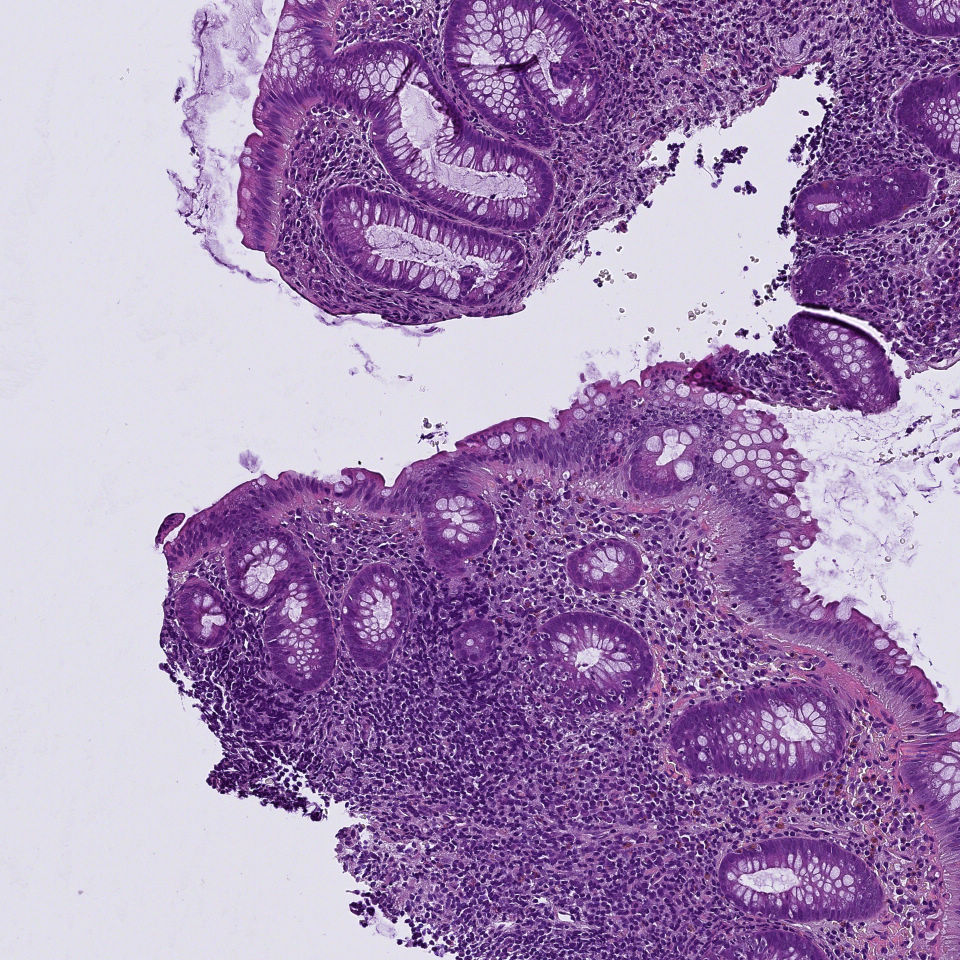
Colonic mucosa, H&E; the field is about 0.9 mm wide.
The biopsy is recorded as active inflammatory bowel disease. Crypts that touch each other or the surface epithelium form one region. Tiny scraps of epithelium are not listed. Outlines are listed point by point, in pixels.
Epithelium:
286,0 258,82 255,130 238,159 236,226 244,246 271,251 286,145 312,105 333,106 370,123 380,159 404,190 475,224 389,193 337,188 324,203 322,226 338,257 384,288 463,309 495,302 527,260 518,242 484,229 523,231 544,218 555,191 547,163 475,130 412,46 368,41 336,52 331,18 341,0; excluding 394,251 406,241 406,235 411,235 419,241 442,246 463,259 482,260 491,265 491,270 487,273 478,265 466,265 453,273 439,266 431,266 414,260 396,259; excluding 440,166 457,166 481,173 502,174 509,178 517,178 522,182 524,189 510,197 473,196 443,183 440,180; excluding 407,87 425,92 428,96 427,107 442,117 433,144 416,146 403,127 402,91
453,0 443,33 444,64 490,125 545,148 554,138 546,113 575,124 599,106 605,90 580,22 558,4
893,0 898,18 912,31 932,38 959,36 959,0
913,83 899,97 901,125 936,156 959,165 959,72
931,181 921,171 900,168 821,182 798,196 794,218 800,229 816,237 863,231 921,203
158,539 172,572 208,551 225,553 234,594 267,609 264,640 274,673 311,692 331,676 337,641 310,563 279,522 289,509 333,501 390,516 398,526 417,520 429,557 450,575 495,539 497,520 485,493 511,477 629,491 655,507 694,508 716,551 714,570 725,597 760,629 849,662 900,719 900,771 941,847 947,921 937,948 946,959 959,959 959,718 880,625 846,600 826,602 802,583 795,559 820,530 798,497 808,474 805,459 788,444 774,414 749,406 758,398 731,379 724,354 659,362 638,380 590,384 552,422 505,420 459,441 453,451 413,463 391,485 361,467 345,468 337,479 293,470 262,474 188,518 170,515
792,318 790,336 822,368 846,408 876,415 897,406 901,383 873,336 856,325 802,311
842,259 832,256 813,259 794,278 792,288 797,299 807,305 815,305 837,295 848,276 848,267
193,581 184,587 178,599 178,619 193,642 206,648 214,647 228,635 232,614 225,599 212,586
383,563 365,568 343,602 343,629 351,654 367,669 390,657 408,627 412,610 403,576
482,618 474,618 463,623 454,634 454,650 457,656 465,662 482,661 490,656 495,648 497,639 495,628 492,623
544,625 530,642 533,663 575,709 619,711 650,685 655,661 646,642 616,619 576,611
569,558 568,574 572,581 599,594 630,589 644,569 638,550 620,539 598,540
847,725 830,691 793,681 692,707 673,725 669,745 679,765 695,775 791,783 816,777 838,760
718,872 719,889 735,906 792,923 867,921 886,901 866,864 825,839 781,837 728,854
708,959 827,958 821,949 806,936 797,932 764,930 752,933 739,945 729,945
Epithelium makes up about 40% of the tissue, in 16 regions, 6 cut by the border.